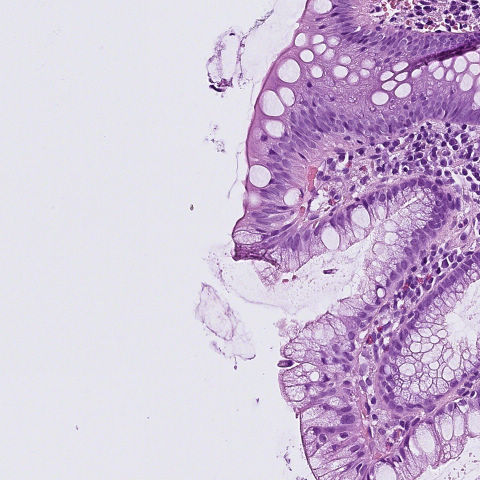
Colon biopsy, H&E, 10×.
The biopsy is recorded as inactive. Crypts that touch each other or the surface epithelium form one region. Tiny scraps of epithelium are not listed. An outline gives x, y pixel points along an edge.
Epithelium:
(307, 0) (291, 44) (264, 76) (246, 157) (269, 178) (263, 185) (246, 181) (244, 212) (230, 234) (231, 257) (249, 260) (269, 289) (328, 252) (325, 229) (338, 234) (339, 251) (357, 242) (356, 230) (366, 236) (377, 230) (372, 256) (364, 260) (368, 280) (359, 293) (342, 298) (335, 312) (302, 325) (296, 321) (286, 331) (280, 353) (293, 364) (281, 369) (278, 382) (301, 420) (305, 460) (315, 479) (377, 479) (385, 469) (395, 479) (418, 479) (428, 467) (459, 460) (467, 439) (479, 437) (469, 427) (471, 415) (479, 417) (479, 386) (467, 399) (450, 399) (479, 377) (479, 335) (474, 348) (461, 352) (457, 368) (429, 368) (413, 350) (414, 338) (442, 326) (479, 280) (479, 250) (418, 305) (383, 350) (375, 377) (379, 399) (392, 413) (410, 417) (396, 453) (369, 456) (360, 440) (364, 426) (351, 404) (349, 374) (360, 334) (462, 201) (414, 177) (377, 186) (316, 221) (296, 214) (312, 167) (341, 140) (387, 138) (426, 122) (479, 126) (479, 32) (384, 26) (364, 12) (367, 0)
Epithelium makes up about 65% of the tissue, in 1 region, 1 cut by the border.